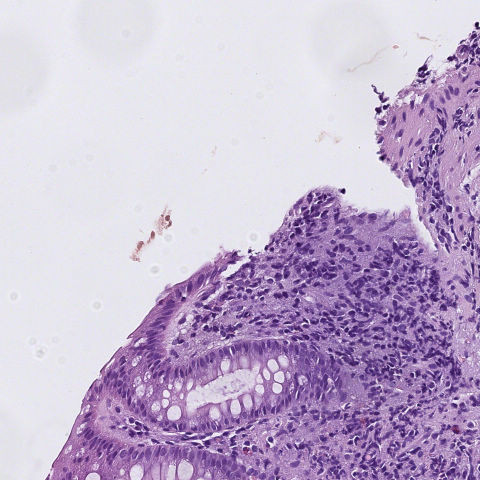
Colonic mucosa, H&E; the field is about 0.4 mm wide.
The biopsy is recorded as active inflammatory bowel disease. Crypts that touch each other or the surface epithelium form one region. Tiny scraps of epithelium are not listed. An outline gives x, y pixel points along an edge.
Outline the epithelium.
(350, 376) (323, 352) (284, 339) (242, 339) (173, 357) (170, 334) (180, 310) (243, 259) (237, 250) (219, 253) (167, 288) (129, 344) (115, 353) (89, 388) (47, 479) (248, 479) (246, 469) (227, 456) (126, 442) (105, 428) (103, 408) (120, 404) (163, 430) (208, 435) (297, 406) (345, 402) (352, 394); excluding (254, 375) (253, 384) (238, 395) (218, 402) (206, 402) (192, 410) (189, 408) (187, 399) (190, 393) (237, 372) (248, 372)
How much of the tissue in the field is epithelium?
About 25%.